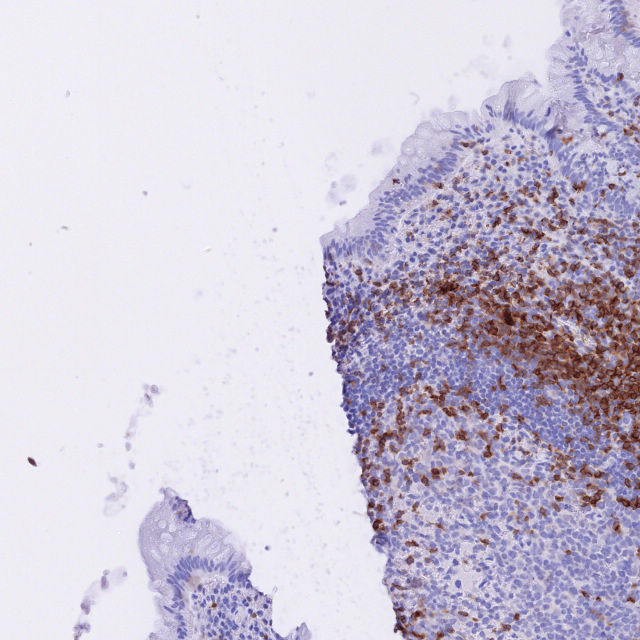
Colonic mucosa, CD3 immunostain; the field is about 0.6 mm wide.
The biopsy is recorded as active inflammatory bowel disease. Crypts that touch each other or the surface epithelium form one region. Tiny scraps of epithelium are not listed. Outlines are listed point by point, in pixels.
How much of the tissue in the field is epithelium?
About 20%.
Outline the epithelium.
(633, 0) (564, 0) (563, 34) (549, 49) (549, 95) (540, 93) (540, 83) (529, 72) (507, 81) (483, 102) (480, 114) (436, 112) (431, 120) (421, 121) (402, 142) (396, 163) (372, 192) (368, 206) (343, 230) (320, 237) (325, 260) (385, 262) (397, 242) (403, 214) (439, 189) (476, 143) (501, 126) (542, 138) (576, 189) (639, 219) (639, 148) (597, 108) (589, 88) (592, 80) (621, 91) (639, 110) (639, 29)
(166, 489) (139, 530) (139, 553) (158, 593) (155, 605) (160, 627) (148, 639) (188, 639) (189, 597) (203, 579) (220, 577) (249, 588) (252, 566) (226, 540) (220, 526) (196, 518) (184, 498)